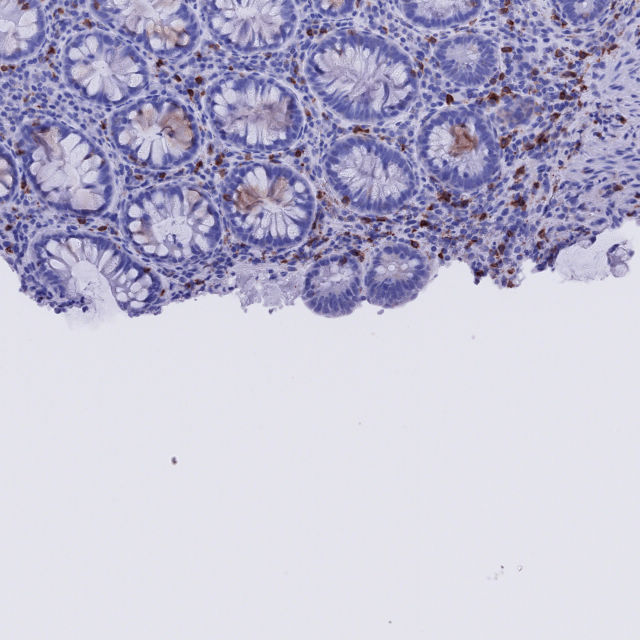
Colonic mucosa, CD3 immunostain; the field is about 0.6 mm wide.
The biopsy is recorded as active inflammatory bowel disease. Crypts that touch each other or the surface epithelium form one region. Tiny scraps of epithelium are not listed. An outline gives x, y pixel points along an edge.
Epithelium:
0,0 0,59 16,61 31,55 47,33 43,6 36,0
28,124 17,147 29,182 41,199 54,210 77,217 95,217 104,212 113,198 114,185 102,149 86,134 61,121
64,47 65,79 91,102 119,105 149,86 146,61 125,42 99,31 80,34
91,0 97,17 159,57 182,57 197,44 198,20 187,0
114,115 111,137 119,151 137,166 148,169 180,166 199,148 196,118 183,103 171,97 143,98
202,0 214,37 241,53 275,49 286,41 297,20 292,0
211,87 206,111 224,140 251,151 273,152 299,135 303,115 297,98 273,77 226,76
319,43 306,73 321,101 345,119 386,123 415,100 418,80 414,67 394,44 356,32 343,32
313,0 316,9 324,17 345,17 353,10 356,0
401,0 404,15 427,29 464,24 478,16 483,0
441,112 418,136 420,158 440,181 463,190 478,189 500,167 499,145 488,122 468,109
441,43 435,56 437,63 453,83 477,86 494,72 498,53 484,37 466,34
535,100 526,95 516,95 502,105 499,110 499,116 503,121 508,123 522,123 530,119 536,111
554,0 560,8 565,19 575,24 588,24 597,20 606,11 613,0
0,144 0,207 11,199 19,186 18,169
32,248 40,276 69,306 85,308 92,303 75,272 81,264 91,266 103,278 119,307 132,316 151,313 161,305 159,277 107,238 60,231 44,234
123,207 121,223 137,253 156,263 192,265 212,253 222,233 221,218 210,198 191,185 154,186
233,171 222,187 222,198 234,234 259,248 300,243 315,207 306,179 267,163 250,163
432,263 416,248 402,244 382,247 366,272 350,255 336,254 320,260 305,274 302,301 326,318 351,314 364,302 393,308 414,298 427,284
327,154 328,182 345,204 360,212 391,214 417,192 418,178 409,163 373,138 350,137
Epithelium makes up about 45% of the tissue, in 20 regions, 7 cut by the border.